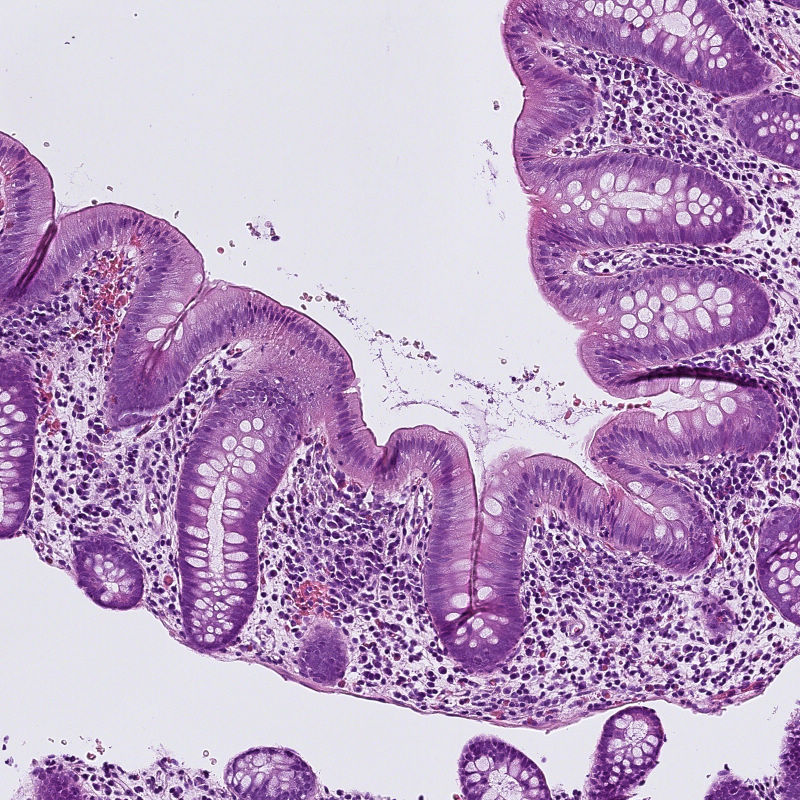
Colon biopsy, H&E, 10×.
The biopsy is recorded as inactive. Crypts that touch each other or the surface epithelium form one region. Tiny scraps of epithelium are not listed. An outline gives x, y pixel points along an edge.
Epithelium:
(0, 132) (6, 198) (0, 308) (53, 294) (102, 249) (136, 250) (140, 278) (118, 332) (105, 395) (119, 430) (166, 405) (200, 362) (226, 343) (274, 342) (315, 375) (335, 462) (381, 490) (398, 488) (415, 472) (431, 483) (426, 600) (448, 653) (476, 673) (493, 671) (523, 633) (531, 519) (544, 505) (565, 511) (617, 549) (692, 574) (715, 547) (705, 510) (684, 487) (635, 461) (750, 455) (764, 450) (778, 430) (773, 402) (752, 378) (664, 366) (764, 332) (771, 306) (750, 277) (723, 266) (667, 266) (599, 278) (573, 271) (579, 255) (594, 249) (728, 242) (744, 225) (741, 200) (707, 171) (635, 149) (578, 160) (551, 156) (597, 105) (587, 86) (539, 51) (541, 41) (650, 60) (726, 96) (766, 85) (766, 64) (716, 0) (511, 0) (501, 27) (523, 87) (512, 154) (532, 205) (528, 243) (540, 292) (583, 331) (580, 360) (606, 392) (629, 400) (670, 391) (699, 403) (661, 418) (649, 401) (633, 404) (595, 433) (590, 459) (616, 487) (604, 487) (565, 458) (518, 453) (478, 489) (465, 442) (430, 425) (398, 429) (378, 444) (363, 419) (351, 358) (333, 335) (257, 291) (212, 285) (199, 252) (163, 219) (116, 203) (57, 217) (47, 169); excluding (612, 198) (623, 193) (643, 193) (652, 196) (660, 196) (662, 204) (656, 208) (650, 209) (628, 207) (621, 204) (615, 206) (612, 202); excluding (662, 18) (671, 14) (680, 14) (685, 16) (690, 24) (689, 33) (683, 36) (671, 33) (662, 23)
(739, 105) (730, 123) (746, 145) (799, 171) (799, 97) (759, 96)
(18, 354) (0, 365) (0, 540) (14, 537) (24, 523) (35, 473) (39, 404) (32, 366)
(257, 373) (217, 393) (180, 475) (181, 617) (203, 654) (229, 646) (254, 610) (260, 520) (308, 426) (307, 400); excluding (225, 478) (226, 480) (223, 484) (225, 495) (221, 505) (222, 512) (220, 523) (223, 528) (222, 546) (220, 549) (223, 568) (215, 572) (211, 568) (212, 552) (209, 549) (211, 539) (208, 528) (209, 511) (213, 504) (212, 496) (221, 478)
(782, 507) (771, 515) (761, 533) (757, 577) (769, 601) (799, 627) (799, 510)
(83, 541) (73, 559) (80, 588) (105, 609) (126, 611) (137, 606) (145, 591) (145, 574) (140, 564) (107, 536) (94, 535)
(321, 623) (303, 643) (298, 663) (303, 673) (325, 687) (343, 677) (349, 658) (347, 646) (339, 631)
(224, 774) (228, 788) (241, 799) (311, 799) (318, 786) (308, 764) (286, 747) (254, 747) (237, 756)
(463, 750) (459, 780) (466, 799) (552, 799) (542, 770) (512, 745) (495, 736) (480, 736)
(654, 710) (629, 706) (607, 721) (589, 781) (589, 799) (639, 799) (633, 799) (631, 791) (656, 766) (666, 737)
(799, 722) (791, 727) (781, 757) (782, 783) (778, 790) (781, 799) (799, 799)
(34, 772) (37, 799) (88, 799) (83, 787) (71, 775) (49, 768) (39, 768)
(705, 799) (758, 799) (741, 781) (731, 778) (715, 784)
Epithelium makes up about 50% of the tissue, in 13 regions, 10 cut by the border.